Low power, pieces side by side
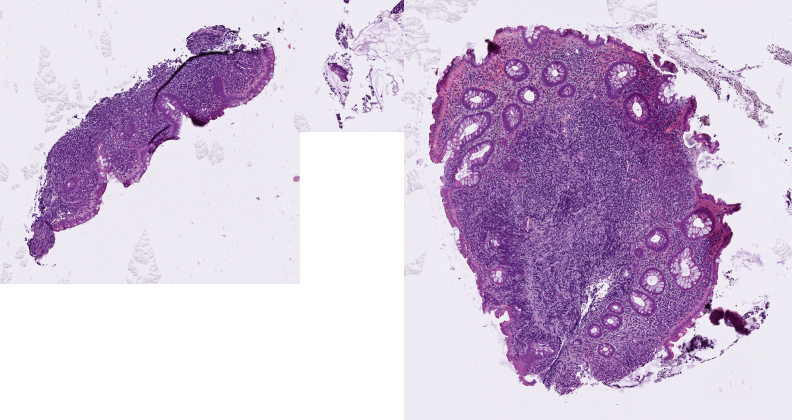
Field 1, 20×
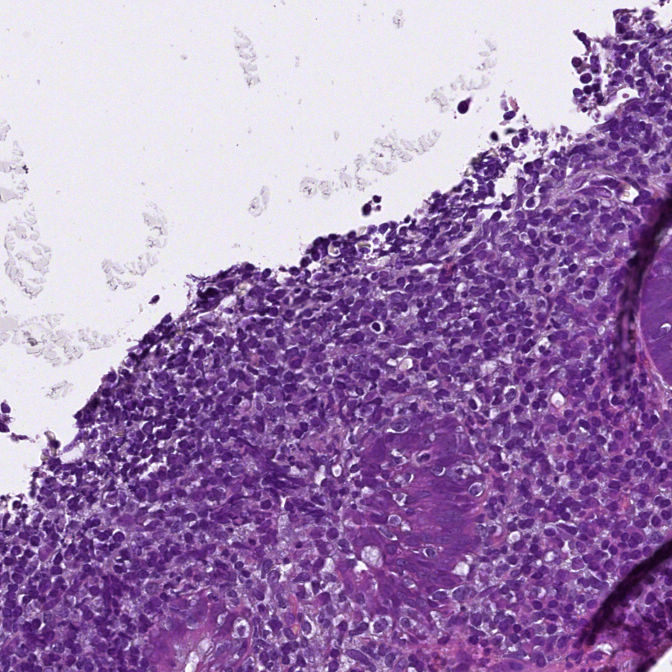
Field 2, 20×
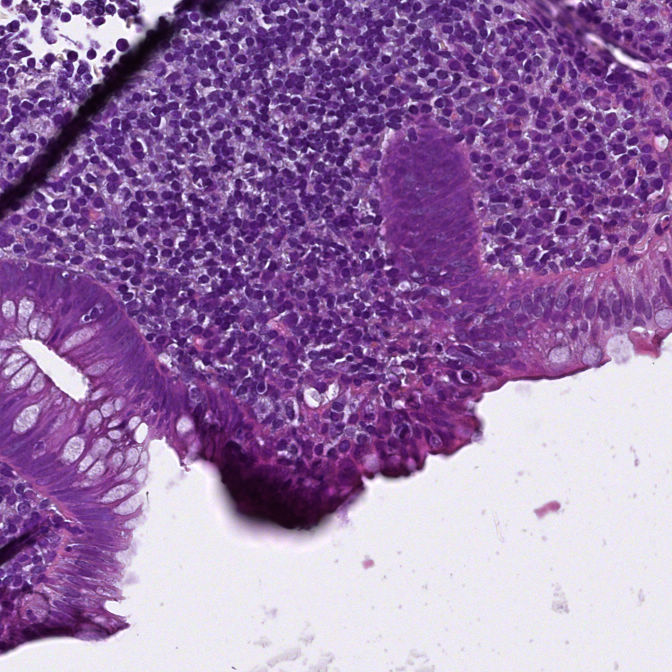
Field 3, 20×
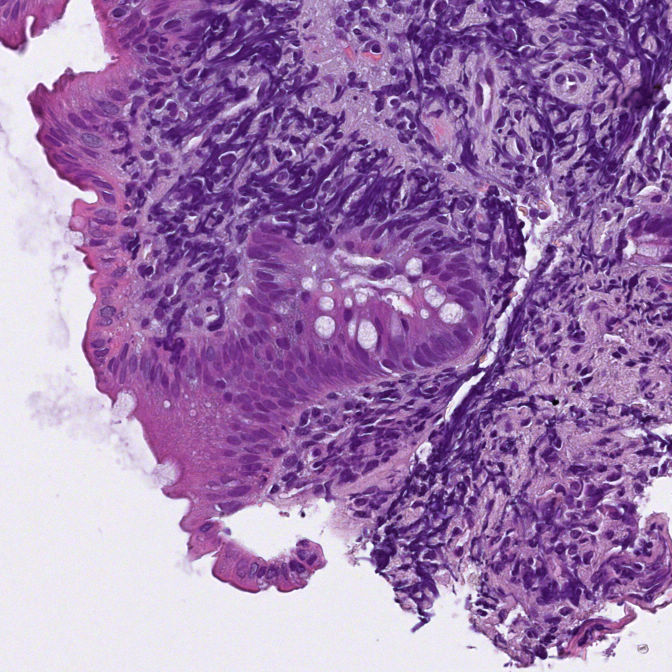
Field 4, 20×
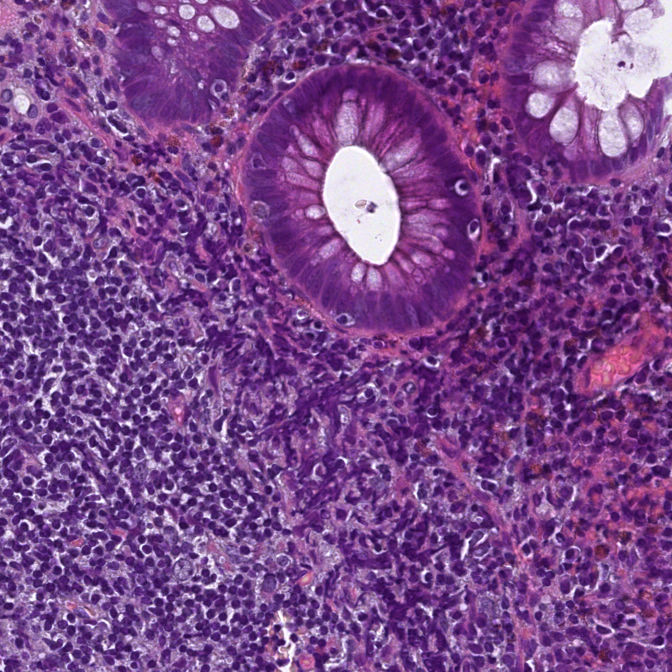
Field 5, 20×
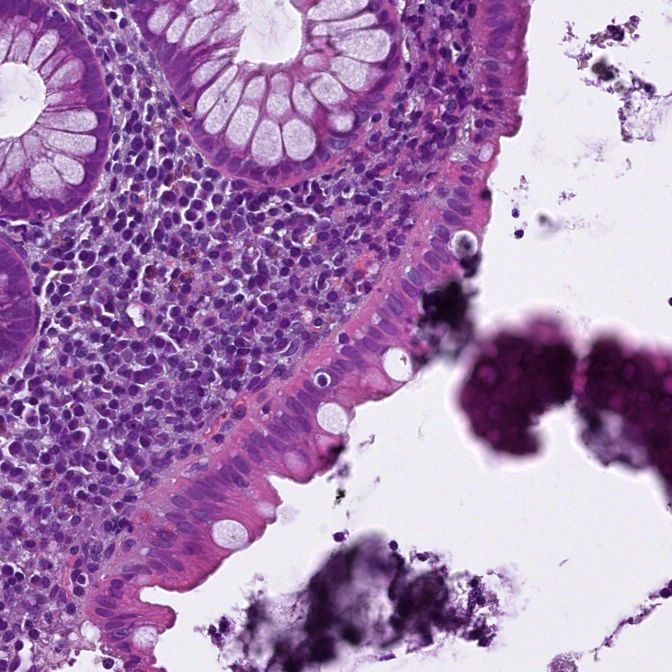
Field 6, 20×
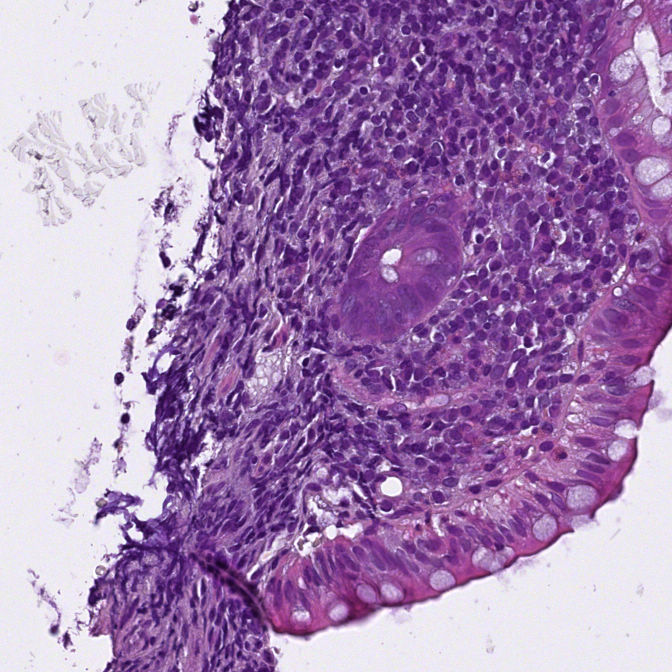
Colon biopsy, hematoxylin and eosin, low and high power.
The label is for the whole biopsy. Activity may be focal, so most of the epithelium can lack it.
Colonic mucosa with active inflammation (intraepithelial neutrophils), in inflammatory bowel disease.